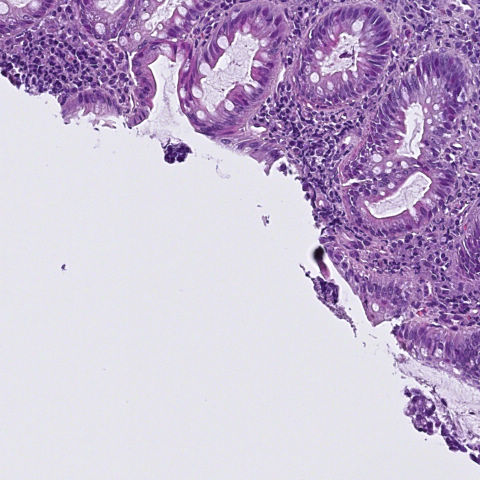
Colonic mucosa, H&E; the field is about 0.4 mm wide.
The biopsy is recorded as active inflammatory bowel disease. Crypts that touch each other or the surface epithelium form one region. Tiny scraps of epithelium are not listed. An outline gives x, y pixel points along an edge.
Epithelium:
0,43 2,37 18,33 36,24 53,8 57,0 30,0 22,6 10,0 0,0
79,0 79,24 89,37 102,43 126,40 132,53 134,98 131,103 124,103 102,90 60,93 58,101 65,124 77,117 79,110 83,116 95,115 88,121 93,126 102,119 102,126 113,128 115,122 108,116 122,116 129,126 147,119 157,91 149,66 162,55 174,64 181,63 177,91 181,110 191,124 234,151 263,162 268,174 281,154 270,141 249,130 247,124 253,111 270,94 282,67 288,26 276,7 266,2 247,6 226,19 206,46 195,49 186,36 218,0 183,0 167,19 151,28 148,23 166,0 125,0 113,13 98,5 104,0; excluding 250,37 257,44 257,48 252,57 249,80 238,81 210,110 204,102 206,92 203,81 206,75 233,46 238,35
380,9 347,5 318,23 304,42 287,82 297,99 331,110 359,99 382,81 395,40 390,21
451,54 426,55 393,79 358,145 340,164 344,205 359,232 396,240 440,216 452,198 456,169 443,150 465,108 470,78; excluding 430,179 429,188 422,198 396,215 378,218 367,208 369,204 391,195 415,172 421,172; excluding 413,102 419,103 423,112 423,133 418,143 420,153 416,158 398,154 398,149 406,132 404,123 405,112
319,238 338,273 360,299 368,319 390,321 401,316 401,324 396,324 391,334 404,351 435,369 456,372 479,390 479,330 450,333 407,317 409,302 401,282 355,271 333,237
479,209 475,222 464,241 464,245 459,251 458,257 459,274 470,279 479,278
Epithelium makes up about 45% of the tissue, in 6 regions, 4 cut by the border.